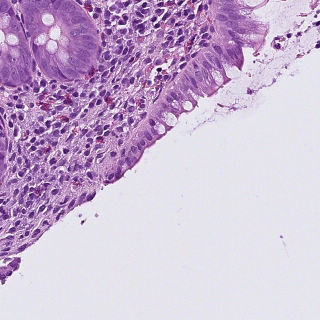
Colonic mucosa, H&E; the field is about 0.3 mm wide.
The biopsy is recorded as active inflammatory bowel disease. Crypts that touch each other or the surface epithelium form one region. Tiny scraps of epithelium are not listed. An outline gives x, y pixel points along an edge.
Epithelium:
0,0 0,85 25,83 38,70 64,82 87,73 98,52 98,34 75,2 26,0 17,13 7,0
256,5 249,5 245,0 211,0 217,39 198,55 156,103 121,151 117,163 107,173 108,183 113,184 140,161 146,150 173,128 171,117 178,120 183,113 191,112 198,105 199,98 211,97 228,83 230,77 227,72 244,64 244,48 257,51 264,45 268,32 265,25 253,17 253,12 258,8
Epithelium makes up about 30% of the tissue, in 2 regions, 2 cut by the border.